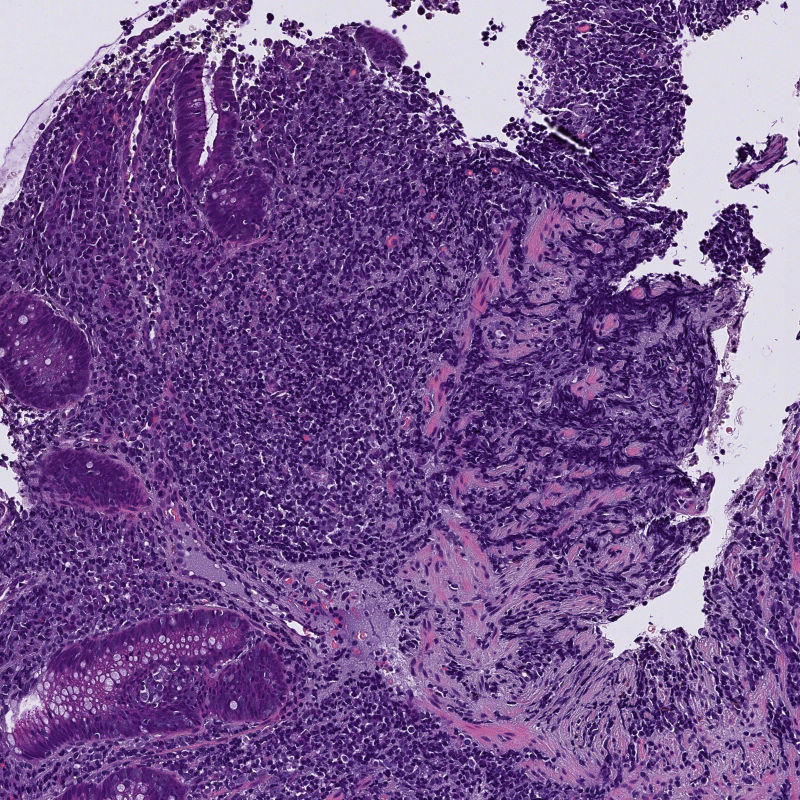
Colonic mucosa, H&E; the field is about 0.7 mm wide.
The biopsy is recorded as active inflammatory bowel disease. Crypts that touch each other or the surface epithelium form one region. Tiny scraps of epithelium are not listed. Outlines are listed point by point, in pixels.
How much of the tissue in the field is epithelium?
About 10%.
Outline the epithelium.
253,1 189,0 184,3 175,14 162,19 154,26 149,27 140,34 131,37 128,40 127,44 121,48 121,51 124,55 128,55 134,52 139,46 144,46 149,40 159,36 163,32 168,31 173,25 204,9 216,7 218,10 214,14 214,16 222,24 227,21 244,23 248,18
195,55 185,65 174,95 179,174 190,191 204,198 204,212 213,230 231,242 246,243 261,226 271,189 261,174 241,169 235,159 240,108 234,93 231,53 221,58 212,79 216,129 213,146 204,156 210,127 204,86 206,57
357,28 355,37 358,43 379,66 398,68 403,64 407,54 397,39 372,26
7,298 0,306 0,374 9,389 39,409 77,401 91,372 83,333 33,296
45,460 41,471 43,482 61,497 109,511 136,509 147,502 139,480 126,467 105,455 62,449
290,686 266,646 212,674 251,639 249,623 236,613 200,608 80,642 26,678 0,712 0,754 40,761 66,745 191,732 211,716 259,722 278,711
187,792 174,777 165,772 132,765 114,773 100,784 72,786 54,799 186,799